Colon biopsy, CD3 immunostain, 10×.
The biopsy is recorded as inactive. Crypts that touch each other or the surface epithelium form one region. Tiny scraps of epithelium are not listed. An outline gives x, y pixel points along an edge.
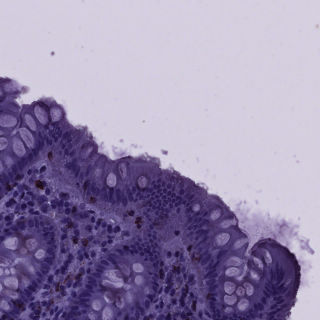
Epithelium:
0,77 0,200 46,158 90,204 132,229 96,263 61,319 143,319 161,291 165,252 175,240 203,277 214,319 289,319 299,285 291,254 268,237 255,239 219,198 142,157 110,159 61,106 21,103 14,83
47,215 23,218 0,232 0,319 18,319 56,264 58,230
Epithelium makes up about 65% of the tissue, in 2 regions, 2 cut by the border.